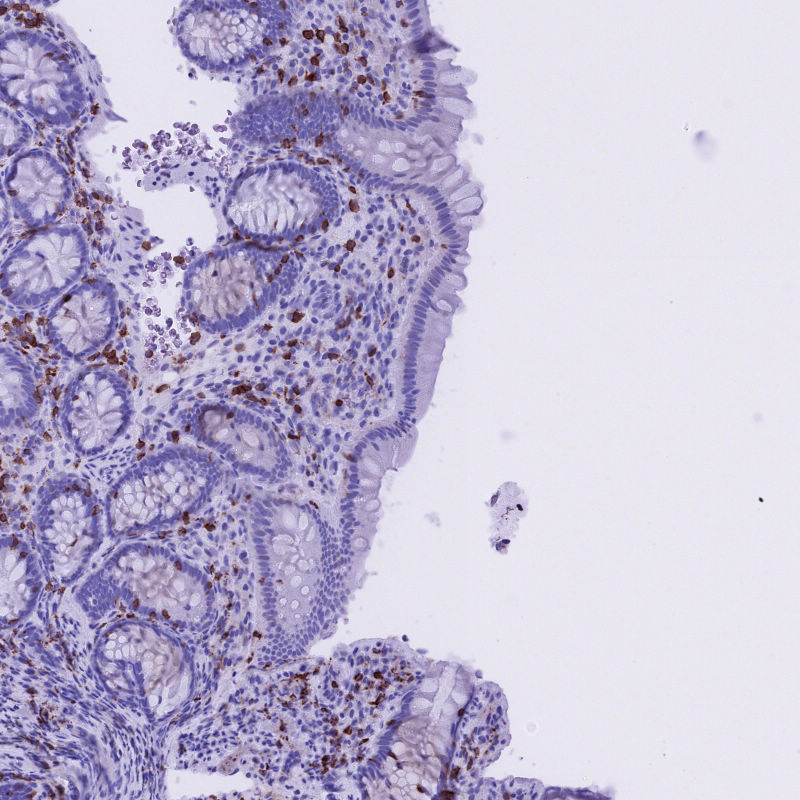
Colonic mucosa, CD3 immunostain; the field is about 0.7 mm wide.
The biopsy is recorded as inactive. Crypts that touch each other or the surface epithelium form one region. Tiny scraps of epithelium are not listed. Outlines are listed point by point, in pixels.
Epithelium:
(0, 108) (0, 157) (16, 152) (28, 143) (29, 126) (23, 118)
(0, 40) (0, 91) (5, 98) (48, 123) (74, 121) (84, 105) (84, 85) (70, 59) (49, 40) (28, 31)
(174, 33) (184, 55) (201, 68) (233, 71) (283, 44) (293, 32) (302, 3) (195, 0) (174, 21)
(426, 0) (393, 0) (414, 68) (407, 113) (383, 117) (355, 99) (300, 90) (252, 103) (232, 120) (251, 144) (317, 146) (368, 188) (419, 201) (439, 240) (401, 339) (395, 409) (351, 448) (333, 505) (319, 509) (268, 495) (251, 507) (259, 581) (254, 653) (261, 668) (293, 664) (330, 637) (362, 585) (381, 482) (415, 447) (466, 285) (469, 236) (482, 196) (454, 151) (466, 96) (454, 49) (430, 24)
(79, 230) (49, 228) (24, 240) (1, 269) (4, 294) (18, 305) (34, 306) (49, 301) (85, 271) (89, 258)
(51, 155) (33, 150) (13, 162) (6, 176) (9, 202) (0, 186) (0, 233) (8, 223) (11, 205) (27, 226) (52, 223) (66, 210) (71, 195) (69, 174)
(293, 260) (275, 247) (251, 243) (208, 253) (184, 279) (190, 318) (210, 332) (242, 328) (291, 293) (297, 281)
(223, 207) (229, 225) (238, 233) (269, 241) (300, 240) (327, 228) (338, 214) (339, 197) (335, 188) (308, 169) (277, 163) (244, 172)
(0, 346) (0, 429) (23, 430) (37, 413) (40, 394) (23, 360)
(106, 281) (94, 279) (67, 294) (50, 313) (44, 334) (49, 343) (64, 355) (83, 359) (97, 354) (113, 335) (117, 323) (117, 296)
(91, 367) (64, 389) (60, 412) (64, 432) (75, 448) (97, 457) (120, 438) (130, 424) (132, 409) (124, 379) (110, 369)
(62, 478) (52, 481) (42, 492) (36, 520) (38, 538) (54, 579) (70, 584) (86, 570) (100, 544) (100, 516) (88, 488)
(224, 468) (210, 455) (191, 447) (170, 448) (151, 456) (110, 490) (106, 499) (109, 534) (135, 535) (186, 521) (218, 491)
(179, 412) (177, 421) (184, 431) (220, 451) (243, 472) (267, 482) (291, 477) (291, 450) (275, 428) (259, 417) (220, 404) (198, 404)
(12, 537) (0, 540) (0, 625) (14, 625) (25, 619) (34, 609) (42, 587) (35, 557) (23, 542)
(76, 598) (90, 620) (117, 606) (189, 629) (203, 629) (215, 616) (215, 592) (205, 575) (166, 548) (142, 542) (119, 551)
(120, 621) (97, 640) (93, 667) (112, 699) (164, 724) (194, 697) (196, 663) (187, 644) (161, 627)
(466, 668) (448, 662) (419, 666) (375, 753) (353, 777) (359, 799) (442, 796) (459, 729) (480, 690)
(0, 790) (0, 799) (32, 799) (32, 792) (22, 784) (11, 784)
(541, 799) (610, 799) (599, 793) (593, 793) (586, 788) (583, 789) (578, 788) (575, 790) (571, 790) (568, 788) (561, 789) (559, 787) (550, 787)
Epithelium makes up about 45% of the tissue, in 20 regions, 11 cut by the border.